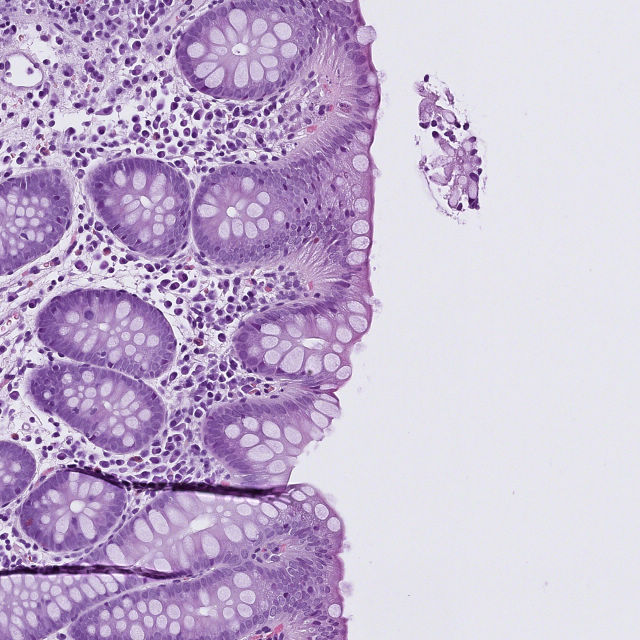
Colonic mucosa, H&E; the field is about 0.6 mm wide.
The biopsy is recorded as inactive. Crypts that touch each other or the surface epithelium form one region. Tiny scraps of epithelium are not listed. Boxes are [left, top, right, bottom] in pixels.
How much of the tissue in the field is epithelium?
About 60%.
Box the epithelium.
[0, 0, 382, 639]
[0, 169, 74, 276]
[28, 288, 176, 455]
[0, 440, 37, 507]